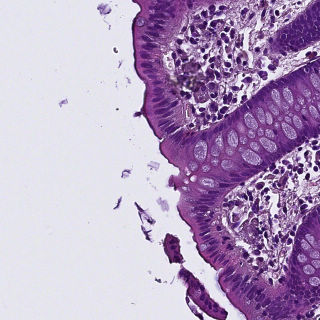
Colonic mucosa, H&E; the field is about 0.3 mm wide.
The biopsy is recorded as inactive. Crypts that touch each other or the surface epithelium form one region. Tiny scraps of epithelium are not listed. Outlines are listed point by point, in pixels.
Epithelium makes up about 55% of the tissue, in 4 regions, 3 cut by the border.
Epithelium:
131,0 138,7 132,45 135,71 144,85 142,112 163,155 178,170 177,210 197,251 246,319 299,319 319,305 319,205 299,227 286,274 277,284 241,259 225,229 222,206 236,187 319,135 319,58 271,81 221,122 190,129 166,55 192,11 231,0
319,0 311,3 277,32 270,43 274,53 287,55 299,52 319,41
168,234 163,243 166,255 171,263 181,263 183,261 183,257 181,254 180,242 175,236
181,268 178,275 193,303 202,312 214,319 226,319 228,313 210,296 199,279 190,271